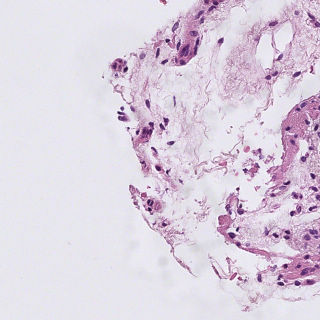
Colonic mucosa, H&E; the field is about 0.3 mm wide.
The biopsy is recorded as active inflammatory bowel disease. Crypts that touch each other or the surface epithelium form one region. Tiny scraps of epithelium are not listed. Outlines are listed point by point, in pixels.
There is no epithelium in this field.